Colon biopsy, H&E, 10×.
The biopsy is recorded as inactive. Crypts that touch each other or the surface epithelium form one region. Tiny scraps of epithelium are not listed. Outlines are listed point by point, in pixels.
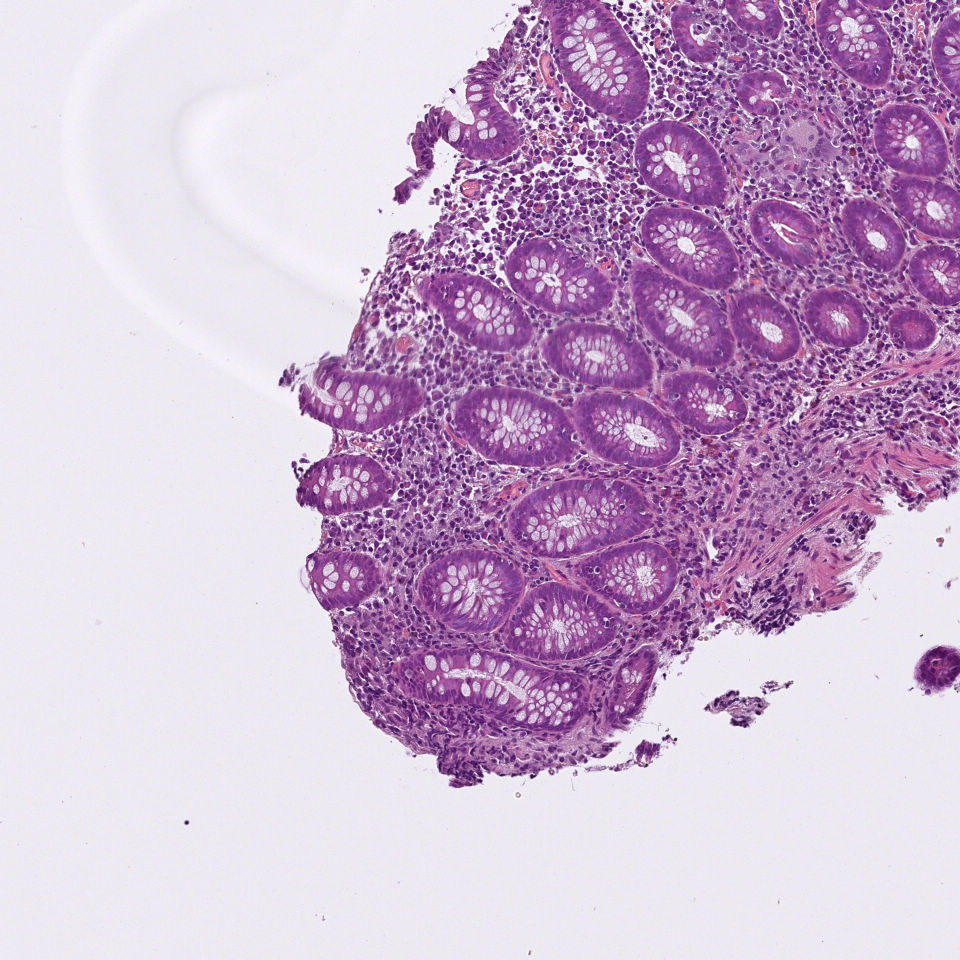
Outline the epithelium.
(617, 21) (595, 0) (527, 0) (530, 3) (518, 8) (518, 17) (500, 46) (490, 47) (487, 58) (466, 77) (465, 99) (473, 122) (465, 123) (448, 110) (433, 109) (416, 127) (411, 141) (416, 168) (394, 188) (394, 199) (404, 204) (431, 174) (439, 139) (467, 156) (484, 160) (503, 157) (516, 147) (518, 130) (496, 99) (496, 85) (516, 58) (517, 40) (526, 35) (525, 17) (542, 13) (549, 19) (557, 64) (582, 100) (622, 121) (640, 115) (650, 93) (650, 78)
(638, 139) (635, 157) (639, 171) (655, 190) (707, 207) (720, 204) (727, 197) (725, 170) (708, 141) (694, 129) (665, 121)
(682, 6) (675, 12) (671, 21) (676, 42) (689, 59) (700, 64) (713, 61) (720, 49) (714, 37) (702, 37) (704, 29) (701, 12) (689, 6)
(727, 0) (730, 16) (745, 31) (763, 37) (775, 37) (780, 32) (784, 22) (774, 0)
(747, 74) (737, 88) (737, 96) (743, 107) (758, 116) (776, 116) (784, 107) (789, 92) (782, 77) (765, 71)
(824, 0) (816, 26) (836, 63) (859, 83) (883, 85) (891, 73) (893, 55) (888, 36) (872, 10) (889, 7) (895, 0)
(889, 107) (877, 120) (874, 139) (883, 160) (898, 172) (891, 182) (898, 210) (929, 237) (958, 238) (959, 193) (929, 179) (942, 173) (948, 163) (943, 133) (921, 108) (909, 104)
(953, 16) (935, 36) (933, 61) (943, 83) (959, 97) (959, 16)
(511, 254) (507, 278) (512, 287) (553, 314) (587, 316) (606, 307) (613, 297) (607, 278) (561, 243) (533, 240)
(646, 216) (641, 228) (643, 242) (654, 259) (674, 275) (671, 278) (650, 265) (639, 264) (632, 276) (637, 313) (658, 341) (677, 356) (711, 368) (725, 367) (731, 359) (734, 335) (759, 358) (779, 363) (796, 354) (802, 342) (799, 328) (780, 302) (761, 293) (743, 293) (734, 300) (727, 317) (712, 298) (685, 283) (720, 290) (737, 279) (736, 252) (713, 220) (689, 209) (666, 206)
(754, 209) (750, 228) (759, 245) (774, 259) (797, 267) (816, 258) (818, 233) (803, 212) (777, 200) (762, 202)
(851, 202) (843, 212) (843, 230) (848, 241) (869, 267) (885, 272) (895, 268) (906, 249) (903, 231) (876, 203) (866, 199)
(920, 250) (910, 265) (911, 281) (930, 302) (943, 307) (953, 306) (959, 302) (959, 256) (949, 248) (936, 245)
(298, 389) (303, 412) (333, 428) (364, 434) (411, 417) (423, 402) (414, 380) (352, 373) (336, 357) (320, 359) (313, 372) (314, 386) (302, 384)
(419, 285) (418, 291) (423, 299) (436, 308) (455, 333) (472, 345) (488, 351) (519, 350) (529, 343) (533, 328) (521, 306) (482, 277) (470, 274) (433, 277)
(543, 346) (544, 356) (559, 374) (596, 388) (632, 391) (648, 385) (654, 374) (644, 348) (613, 326) (571, 323) (554, 332)
(663, 384) (668, 407) (682, 423) (702, 433) (728, 433) (747, 414) (748, 406) (738, 388) (710, 375) (685, 372)
(816, 293) (805, 306) (806, 321) (814, 335) (839, 348) (858, 345) (870, 327) (862, 303) (835, 289)
(901, 308) (889, 324) (893, 341) (898, 347) (910, 352) (927, 348) (937, 332) (931, 318) (920, 310)
(297, 489) (305, 505) (324, 515) (336, 516) (381, 504) (391, 494) (392, 484) (369, 457) (342, 455) (316, 462) (301, 477)
(455, 409) (455, 425) (463, 438) (505, 465) (553, 467) (568, 461) (577, 448) (563, 409) (528, 391) (482, 388) (467, 394)
(650, 507) (625, 482) (570, 479) (527, 496) (509, 518) (509, 532) (523, 549) (556, 561) (639, 535) (650, 525)
(579, 400) (575, 411) (578, 429) (586, 445) (602, 458) (632, 468) (656, 469) (678, 454) (681, 440) (672, 422) (644, 400) (612, 393) (595, 393); excluding (626, 425) (639, 425) (650, 431) (656, 438) (654, 445) (647, 446) (635, 442) (628, 435)
(370, 557) (332, 551) (314, 553) (308, 559) (309, 583) (325, 610) (357, 605) (374, 593) (381, 573)
(679, 571) (661, 545) (641, 541) (584, 561) (577, 572) (581, 587) (552, 582) (520, 602) (525, 586) (519, 571) (497, 552) (472, 548) (431, 565) (418, 591) (426, 609) (454, 629) (478, 634) (505, 623) (512, 651) (560, 663) (614, 639) (619, 620) (607, 601) (634, 615) (656, 610) (672, 595)
(396, 670) (397, 683) (410, 697) (434, 705) (470, 706) (534, 734) (568, 733) (590, 708) (587, 686) (576, 674) (546, 670) (475, 645) (426, 650)
(647, 647) (623, 663) (613, 678) (613, 688) (603, 714) (603, 724) (611, 730) (626, 727) (643, 708) (659, 665) (656, 655)
(948, 647) (937, 647) (930, 650) (921, 659) (914, 673) (919, 683) (939, 691) (951, 686) (957, 680) (959, 654)
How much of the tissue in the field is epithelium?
About 40%.